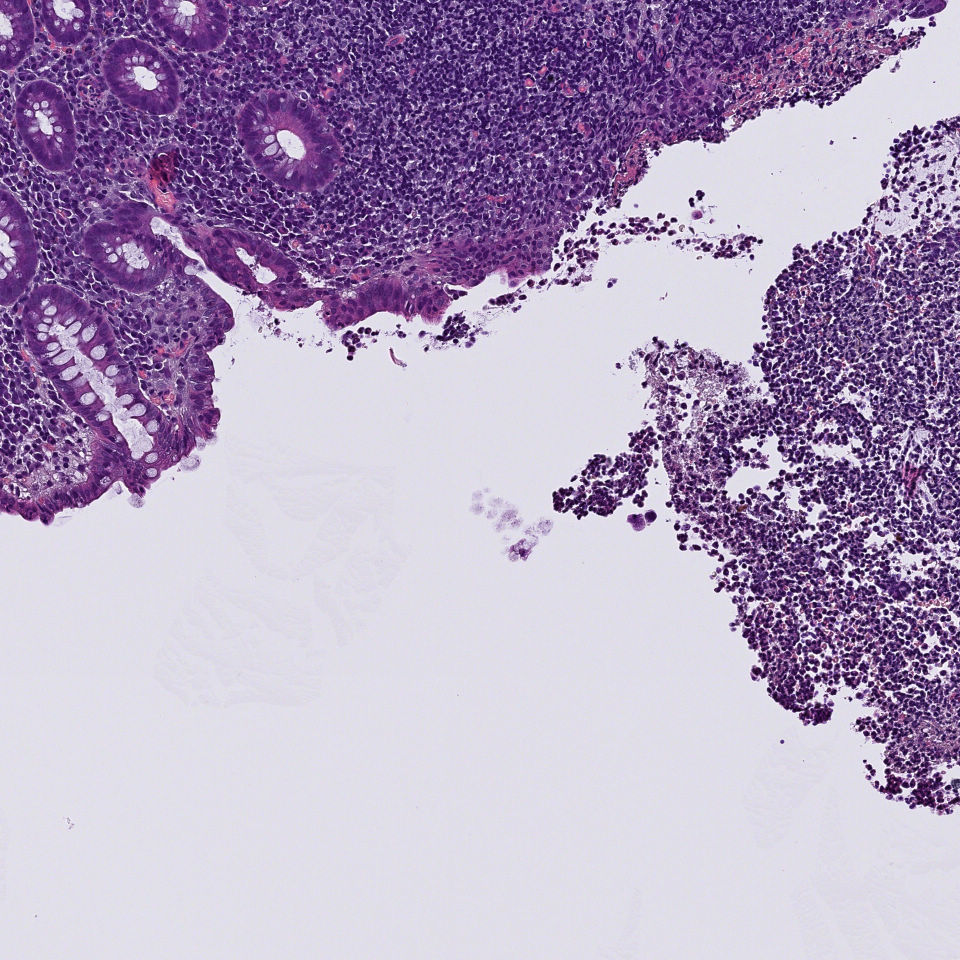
Colonic mucosa, H&E; the field is about 0.9 mm wide.
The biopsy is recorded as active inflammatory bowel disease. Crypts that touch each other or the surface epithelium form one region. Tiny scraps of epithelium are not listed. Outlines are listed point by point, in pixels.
Epithelium:
(26, 0) (0, 0) (0, 68) (18, 65) (33, 47) (35, 25)
(37, 81) (28, 85) (16, 101) (16, 125) (36, 159) (57, 171) (67, 168) (75, 158) (73, 116) (58, 89)
(41, 0) (41, 18) (55, 41) (71, 46) (87, 36) (91, 22) (91, 6) (88, 0)
(119, 41) (107, 53) (104, 64) (112, 91) (135, 108) (156, 115) (169, 114) (179, 100) (179, 82) (169, 61) (138, 39)
(148, 0) (155, 25) (187, 49) (201, 52) (214, 48) (227, 32) (227, 16) (218, 0)
(252, 100) (240, 115) (239, 128) (257, 167) (298, 191) (324, 185) (332, 177) (339, 147) (322, 119) (286, 93) (264, 93); excluding (279, 132) (288, 131) (300, 140) (304, 149) (304, 153) (300, 158) (292, 157) (287, 153) (286, 149) (281, 145) (278, 139)
(906, 13) (914, 19) (925, 18) (941, 12) (946, 2) (945, 0) (913, 0) (907, 7)
(0, 511) (47, 524) (65, 509) (90, 505) (118, 483) (133, 494) (143, 494) (164, 471) (213, 436) (220, 411) (214, 403) (210, 353) (232, 329) (233, 312) (193, 272) (195, 260) (154, 231) (155, 219) (178, 228) (186, 245) (225, 282) (285, 312) (320, 302) (322, 318) (334, 329) (385, 312) (435, 323) (453, 299) (466, 294) (456, 287) (475, 287) (491, 275) (504, 275) (517, 284) (545, 272) (561, 229) (548, 226) (501, 242) (449, 241) (428, 256) (425, 280) (413, 284) (385, 278) (342, 296) (330, 288) (310, 286) (294, 262) (254, 234) (204, 228) (141, 201) (124, 203) (88, 231) (84, 247) (99, 271) (129, 291) (151, 290) (175, 275) (202, 298) (206, 324) (188, 363) (186, 410) (177, 420) (170, 419) (142, 394) (100, 313) (62, 287) (36, 290) (22, 313) (28, 345) (68, 405) (87, 422) (91, 455) (78, 480) (40, 497) (19, 498) (0, 487); excluding (62, 329) (75, 342) (78, 351) (87, 359) (87, 368) (89, 370) (97, 371) (114, 391) (117, 400) (121, 403) (121, 407) (125, 411) (125, 415) (129, 419) (136, 421) (142, 427) (145, 434) (151, 439) (150, 448) (142, 455) (136, 456) (128, 440) (115, 423) (115, 417) (91, 381) (84, 376) (82, 371) (77, 369) (78, 361) (69, 354) (68, 349) (64, 346) (60, 334)
(0, 190) (0, 303) (5, 305) (14, 301) (34, 276) (38, 246) (22, 206) (10, 193)
Epithelium makes up about 15% of the tissue, in 9 regions, 6 cut by the border.